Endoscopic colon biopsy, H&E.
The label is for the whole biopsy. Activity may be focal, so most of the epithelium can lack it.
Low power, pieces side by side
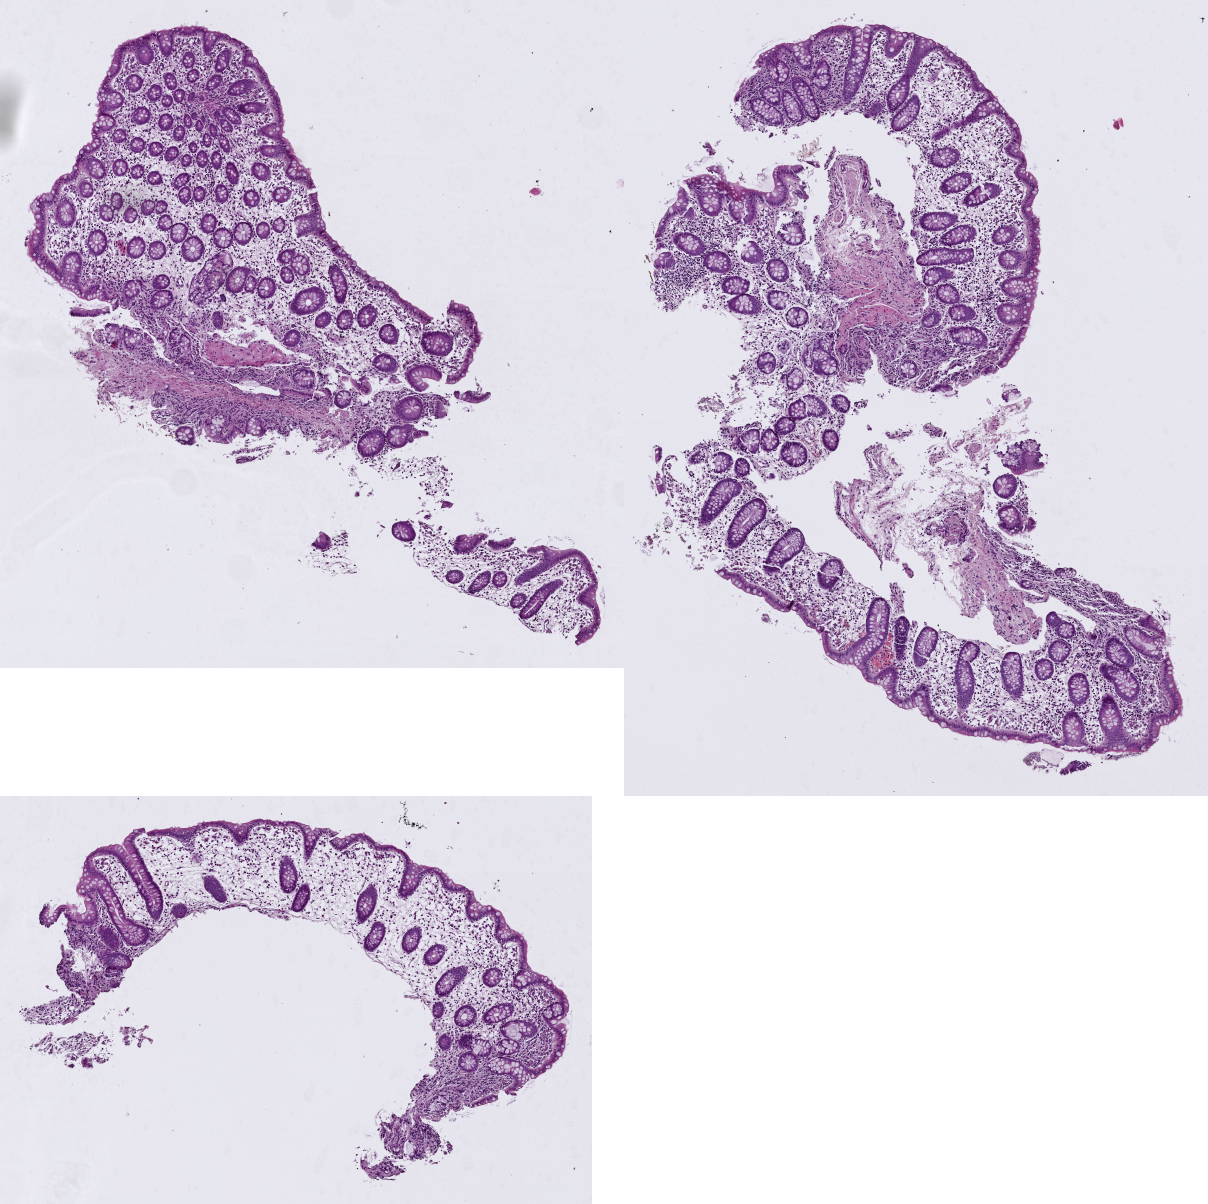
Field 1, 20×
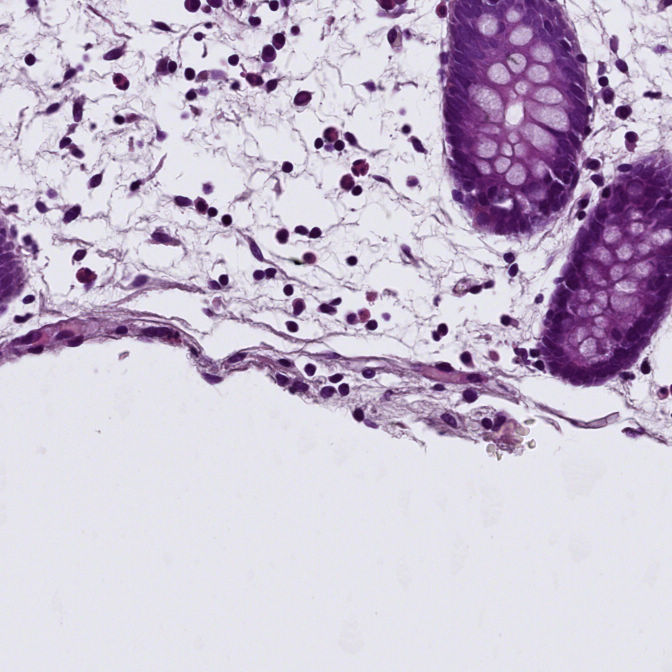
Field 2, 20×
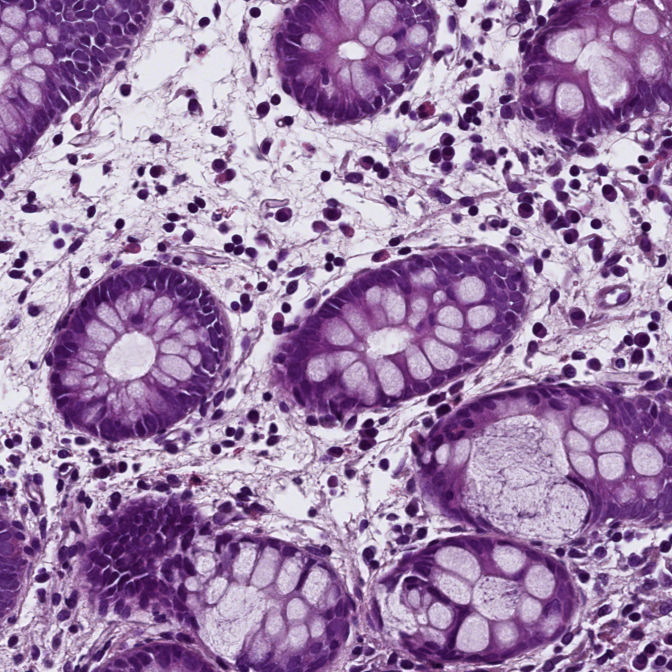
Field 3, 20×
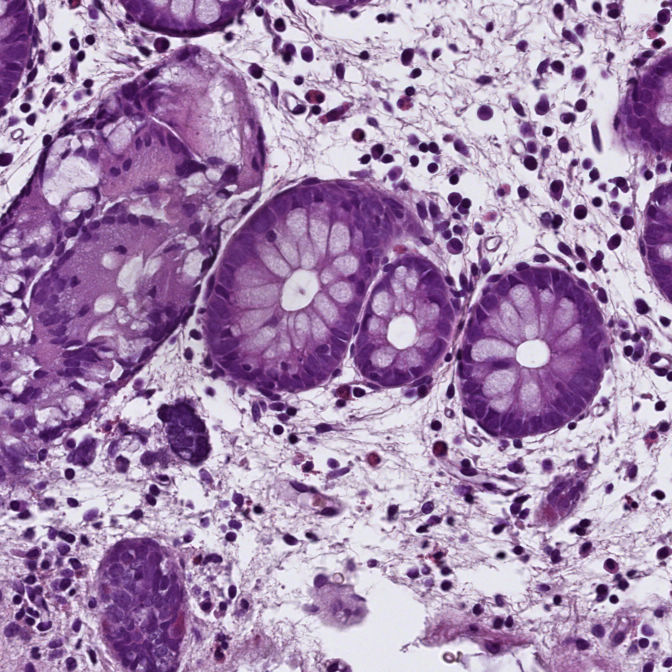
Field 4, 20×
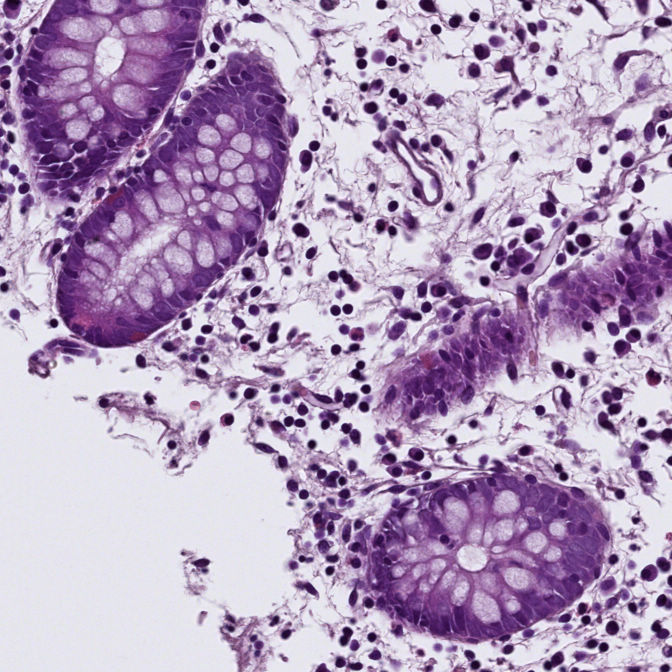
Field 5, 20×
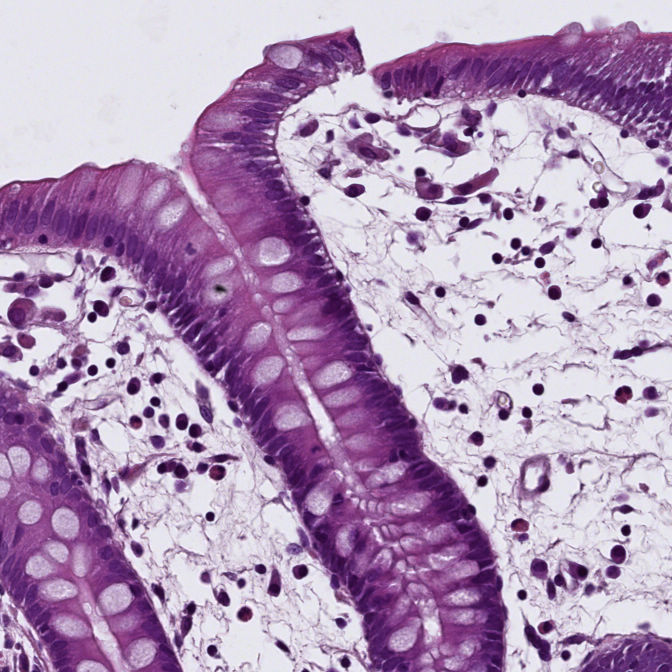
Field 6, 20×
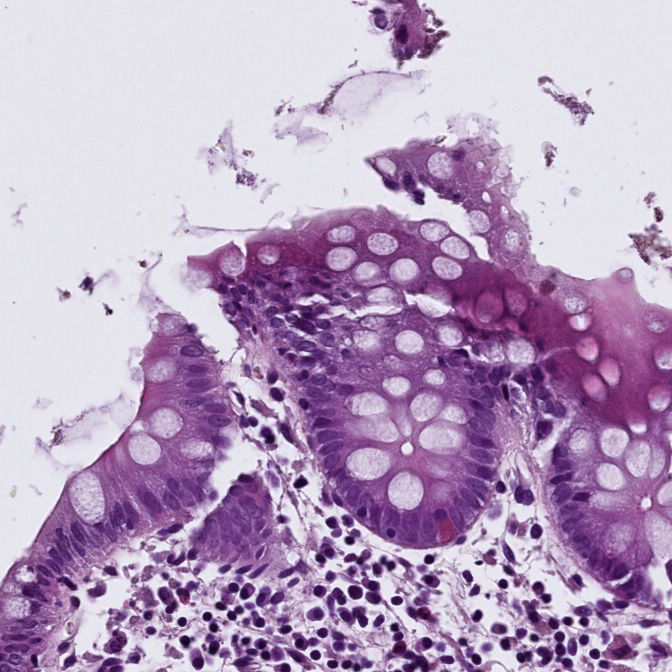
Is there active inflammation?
Inactive: the epithelium is free of neutrophils.